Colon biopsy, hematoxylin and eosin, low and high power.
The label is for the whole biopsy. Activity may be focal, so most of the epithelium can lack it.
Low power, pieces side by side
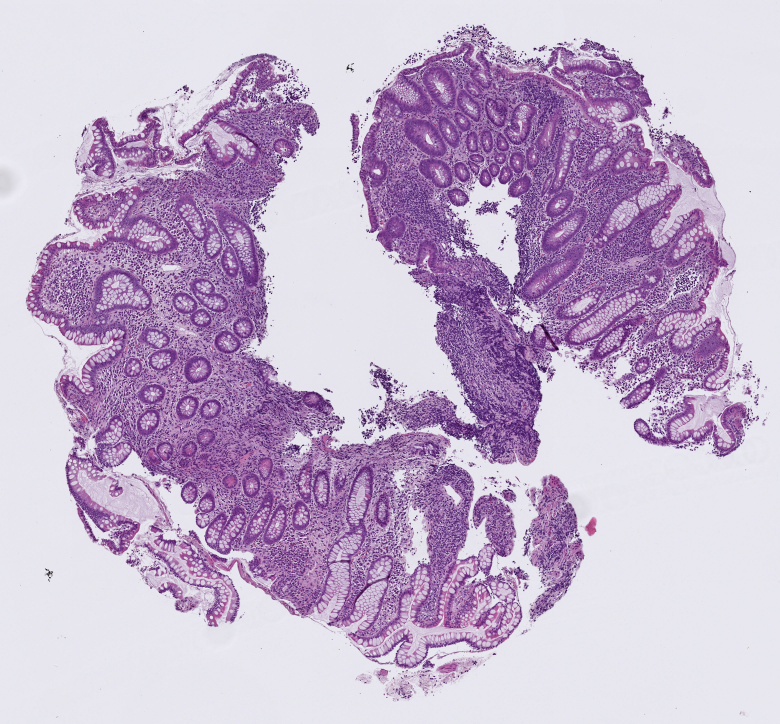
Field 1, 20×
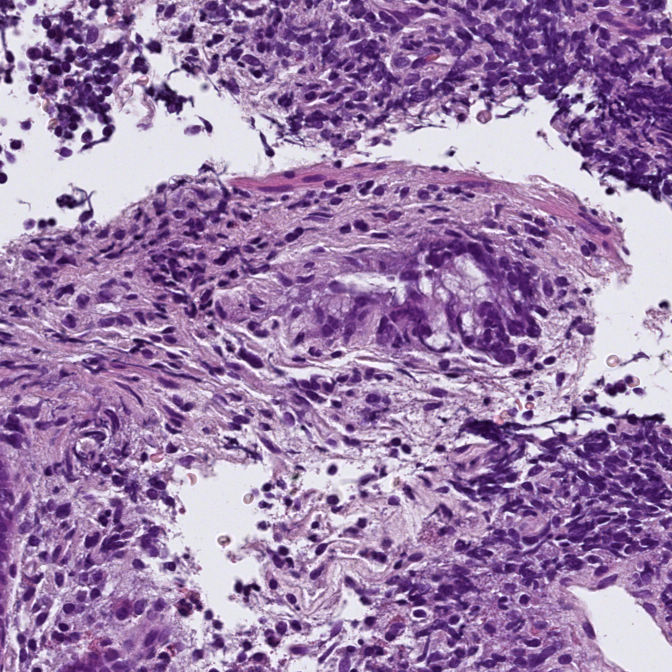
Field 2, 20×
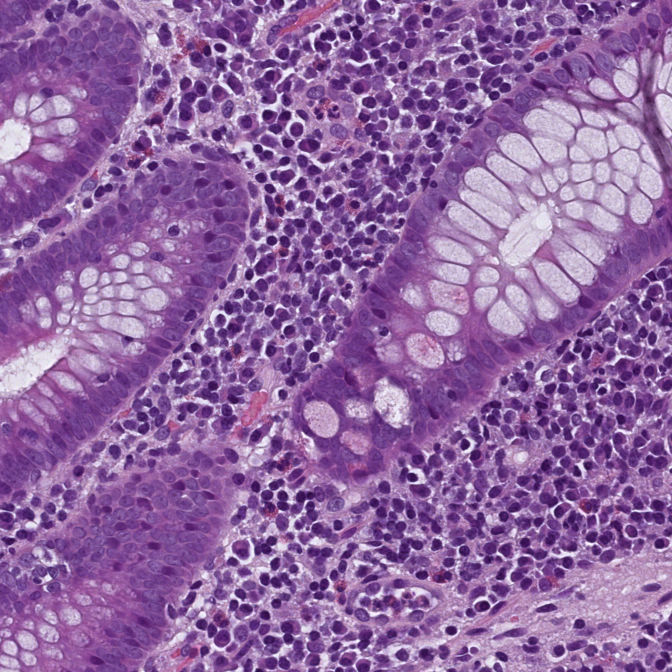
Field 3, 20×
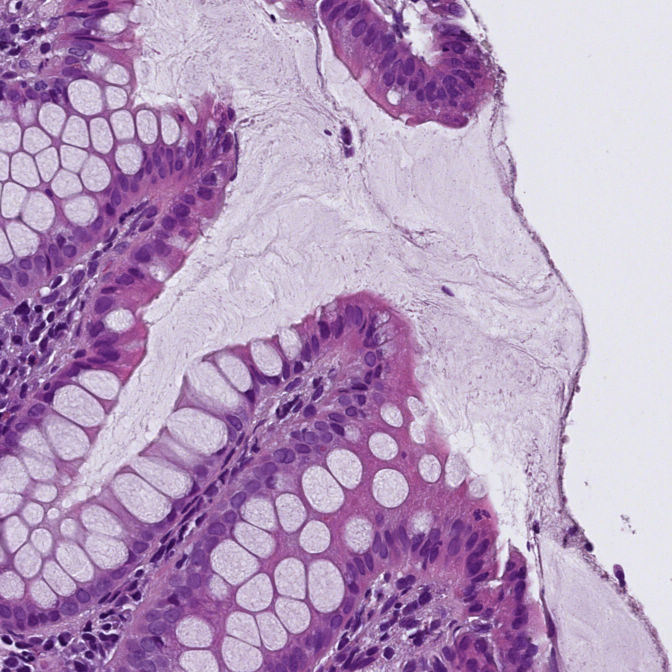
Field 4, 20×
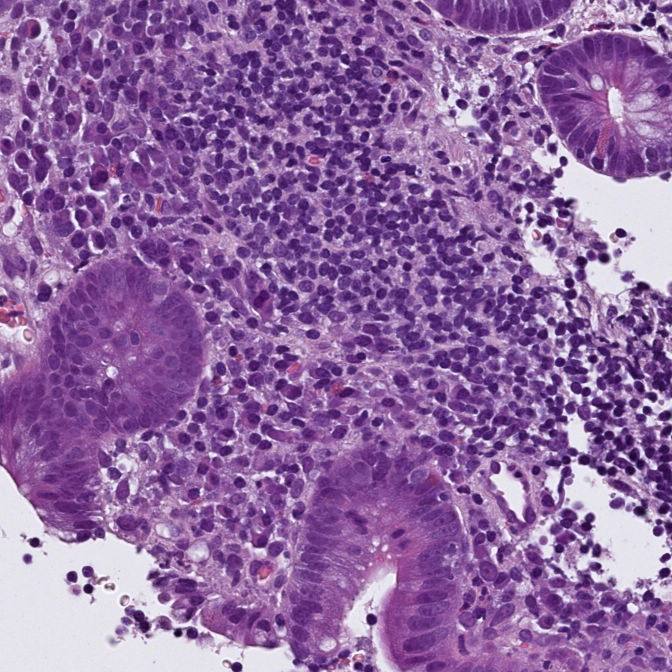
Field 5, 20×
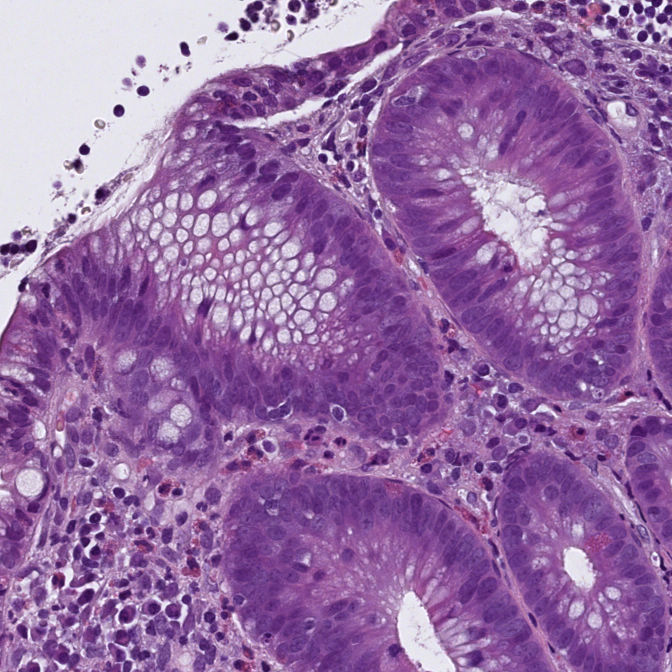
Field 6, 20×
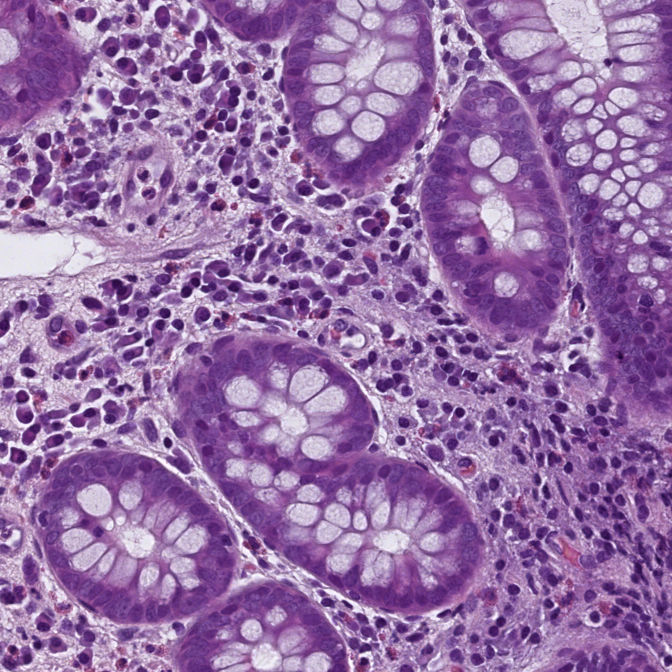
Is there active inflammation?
Inflammatory bowel disease, active.